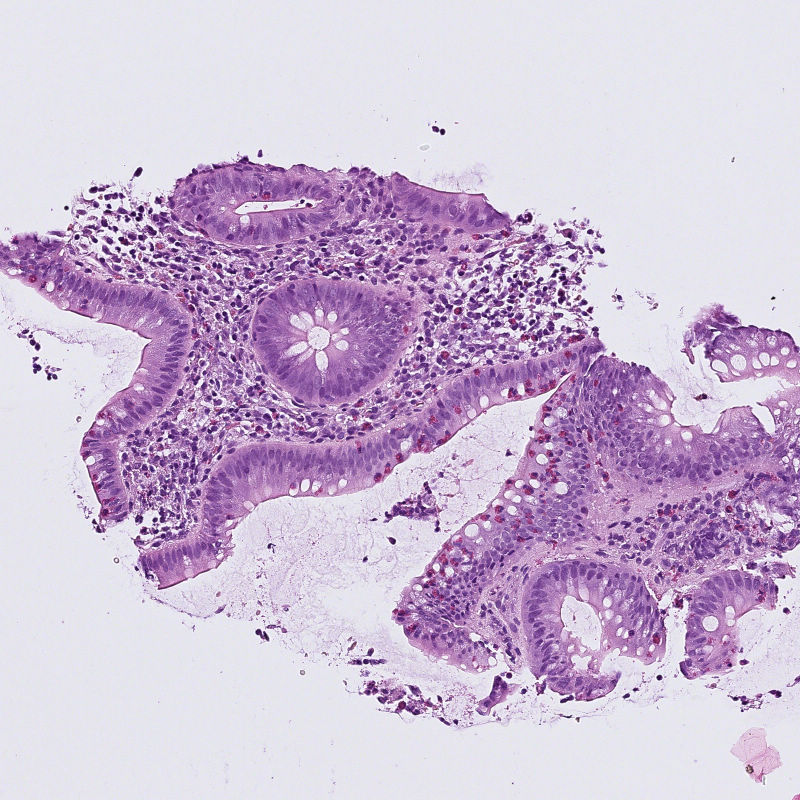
Colonic mucosa, H&E; the field is about 0.7 mm wide.
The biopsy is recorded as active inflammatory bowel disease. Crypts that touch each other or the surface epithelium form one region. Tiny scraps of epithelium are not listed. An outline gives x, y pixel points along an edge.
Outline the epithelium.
(0, 241) (4, 274) (33, 287) (60, 308) (122, 327) (148, 341) (130, 384) (97, 414) (81, 445) (100, 516) (107, 523) (120, 523) (131, 503) (121, 480) (119, 442) (153, 418) (179, 386) (191, 341) (188, 316) (165, 293) (83, 274) (61, 254) (57, 240) (28, 235) (8, 244)
(175, 205) (184, 220) (205, 234) (247, 247) (318, 230) (331, 220) (338, 203) (332, 189) (314, 178) (233, 166) (188, 184)
(394, 179) (394, 195) (401, 209) (418, 220) (454, 225) (472, 233) (493, 231) (508, 222) (507, 215) (498, 211) (482, 195) (441, 192) (422, 186) (402, 174)
(799, 347) (784, 331) (740, 326) (721, 304) (699, 314) (683, 335) (680, 351) (694, 361) (692, 349) (701, 344) (722, 382) (775, 375) (794, 385) (760, 404) (772, 417) (772, 433) (741, 407) (727, 411) (710, 432) (680, 424) (671, 411) (675, 398) (667, 384) (646, 368) (606, 355) (599, 342) (479, 368) (450, 384) (415, 417) (348, 444) (267, 442) (240, 449) (209, 479) (194, 536) (153, 550) (138, 564) (148, 580) (164, 588) (195, 578) (226, 560) (233, 550) (232, 531) (260, 503) (366, 490) (412, 453) (442, 446) (490, 408) (549, 392) (515, 474) (484, 512) (444, 544) (404, 591) (394, 613) (411, 645) (462, 671) (481, 673) (497, 665) (497, 654) (465, 628) (474, 603) (495, 574) (536, 537) (587, 535) (595, 467) (623, 476) (641, 469) (699, 488) (755, 466) (775, 477) (757, 495) (758, 503) (768, 512) (799, 520)
(418, 304) (356, 282) (296, 281) (264, 301) (252, 339) (266, 371) (288, 392) (322, 405) (344, 403) (390, 374) (406, 349)
(555, 561) (532, 576) (521, 601) (526, 659) (536, 677) (590, 702) (617, 686) (618, 676) (600, 672) (615, 649) (646, 666) (662, 660) (665, 617) (639, 575) (584, 558); excluding (566, 596) (586, 602) (598, 615) (601, 626) (598, 649) (593, 650) (584, 645) (579, 638) (574, 638) (565, 629) (562, 605)
(795, 568) (781, 561) (766, 561) (758, 567) (758, 575) (724, 570) (702, 582) (694, 591) (685, 621) (686, 657) (678, 665) (683, 676) (693, 680) (730, 670) (741, 650) (734, 622) (757, 607) (774, 607) (779, 592) (775, 580) (793, 577)
(520, 686) (517, 683) (508, 683) (497, 676) (494, 679) (490, 694) (476, 703) (476, 712) (481, 716) (489, 715) (493, 707) (503, 702) (508, 695) (512, 695)
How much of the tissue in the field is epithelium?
About 45%.